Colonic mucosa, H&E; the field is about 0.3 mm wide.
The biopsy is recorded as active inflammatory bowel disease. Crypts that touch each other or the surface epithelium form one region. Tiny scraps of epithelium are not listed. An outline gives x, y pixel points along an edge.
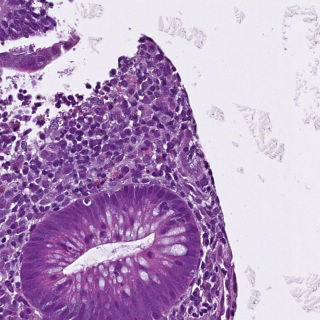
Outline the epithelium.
79,38 73,34 68,41 61,41 46,48 37,48 30,45 0,53 0,79 4,69 21,72 43,69 57,59 63,51 69,50
0,0 0,44 39,36 54,25 51,15 28,0
186,203 157,184 127,184 53,213 24,248 25,296 50,319 161,319 201,257; excluding 154,236 153,240 149,244 140,245 139,249 136,252 126,255 120,255 115,259 108,259 92,265 84,266 81,269 70,274 66,274 64,272 64,270 69,265 72,264 92,248 98,248 105,244 113,243 122,244 137,241 151,234
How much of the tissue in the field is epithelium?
About 35%.